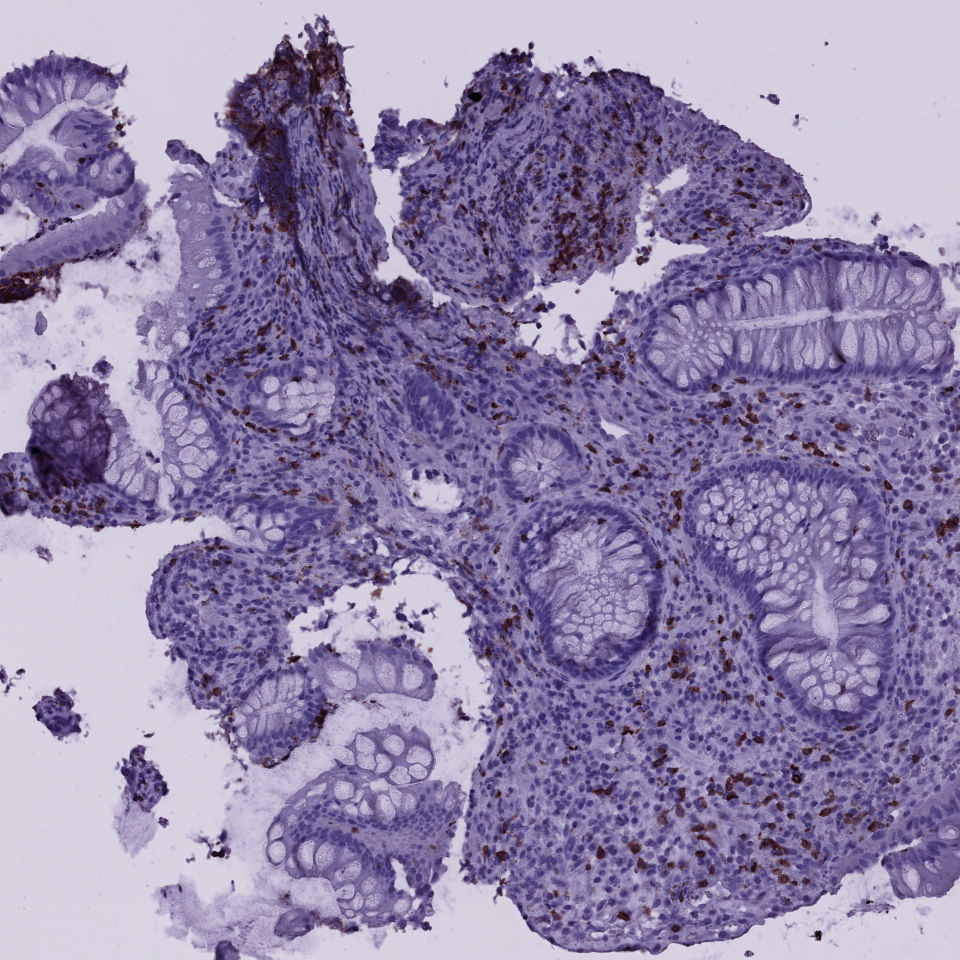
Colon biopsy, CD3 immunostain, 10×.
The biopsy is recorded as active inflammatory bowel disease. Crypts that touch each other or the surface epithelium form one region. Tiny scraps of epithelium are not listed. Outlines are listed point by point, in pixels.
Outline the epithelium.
121,74 83,60 54,58 17,69 1,82 0,155 58,106 85,104 55,128 65,149 61,159 51,148 30,145 0,174 0,215 19,202 47,223 81,216 10,250 0,259 0,282 21,271 57,269 115,250 144,226 146,193 133,162 115,141 113,118 99,109 115,98
178,138 167,143 165,154 180,167 169,178 167,200 178,239 179,277 162,299 143,308 135,323 145,341 154,335 154,354 136,364 134,389 158,417 160,454 154,456 137,444 126,414 110,398 109,385 93,378 64,375 50,381 27,415 30,457 47,455 148,515 177,513 192,505 218,477 231,453 230,438 214,409 193,394 181,371 201,326 226,311 239,288 237,257 225,206 213,184 213,166
959,261 936,268 908,252 830,252 726,277 654,310 638,353 682,395 735,375 789,385 937,378 952,366 959,317 943,312 942,278 959,293
341,362 304,357 269,366 241,385 236,404 259,426 296,442 309,441 335,422 347,396 349,371
406,371 402,377 403,406 414,431 429,442 448,441 457,424 454,404 428,376
211,508 212,515 238,541 237,552 266,559 297,550 325,535 340,512 336,505 312,505 259,493 236,494
526,425 510,434 498,460 508,500 534,506 511,536 507,569 535,613 549,662 577,681 599,682 655,637 665,570 645,529 621,508 549,499 583,485 589,466 561,429
723,464 682,505 693,558 747,611 762,672 801,719 828,730 868,719 896,660 880,502 836,467
438,673 424,652 399,641 361,638 350,650 326,642 254,678 235,698 224,730 234,748 271,770 316,740 346,704 371,697 430,702
420,727 357,731 273,818 268,865 294,881 322,881 337,908 326,914 289,900 277,937 292,941 317,925 342,934 358,925 419,929 433,914 467,794 435,777 438,755
959,771 938,793 850,848 827,869 829,885 880,866 900,901 945,897 959,881
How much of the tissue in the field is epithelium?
About 30%.